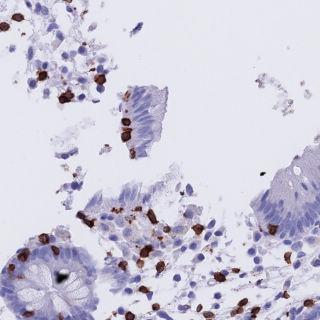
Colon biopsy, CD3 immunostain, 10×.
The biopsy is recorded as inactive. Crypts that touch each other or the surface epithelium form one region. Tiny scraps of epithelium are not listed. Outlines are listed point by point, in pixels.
Epithelium:
(154, 85) (132, 85) (120, 95) (122, 139) (134, 160) (146, 158) (162, 135) (167, 95)
(2, 271) (0, 294) (20, 318) (95, 319) (98, 266) (84, 248) (46, 244) (23, 249)
(172, 177) (169, 175) (162, 180) (146, 186) (145, 191) (141, 189) (143, 186) (142, 183) (134, 181) (124, 184) (117, 196) (105, 197) (102, 191) (97, 191) (88, 200) (83, 211) (91, 215) (97, 215) (103, 212) (124, 211) (127, 208) (153, 205) (157, 202) (158, 197) (169, 189)
(319, 145) (278, 172) (269, 187) (250, 202) (257, 220) (271, 236) (305, 234) (319, 219)
Epithelium makes up about 30% of the tissue, in 4 regions, 2 cut by the border.